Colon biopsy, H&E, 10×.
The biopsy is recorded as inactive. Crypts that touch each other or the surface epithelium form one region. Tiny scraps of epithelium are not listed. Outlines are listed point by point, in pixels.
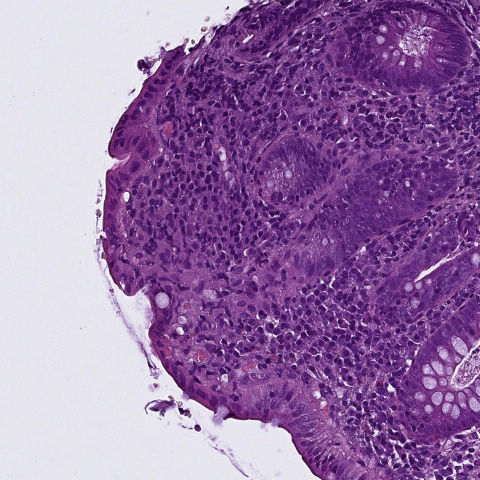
Epithelium:
171,50 119,120 108,147 117,161 106,177 102,245 111,277 126,295 142,295 149,302 152,351 187,398 200,403 221,421 250,420 283,428 307,467 320,479 381,479 360,468 343,450 322,401 302,387 284,381 241,382 236,377 224,386 207,388 199,384 170,339 170,324 184,294 182,276 173,270 130,262 124,237 127,195 138,186 139,174 159,153 157,111 184,55 180,48
316,0 285,0 243,15 232,26 229,42 238,55 255,57 305,22
336,36 333,56 343,74 407,92 438,91 466,66 471,50 457,18 412,0 381,1
289,136 263,158 252,175 251,194 256,200 294,209 321,196 338,179 342,166 335,155 308,138
456,173 436,162 408,157 367,158 323,201 300,239 279,254 277,264 306,279 333,271 372,236 442,201 456,188
479,205 458,215 375,289 372,297 382,317 392,323 408,321 479,271
479,291 426,343 398,390 398,419 405,432 421,443 444,440 479,425 479,374 463,387 455,378 479,342
Epithelium makes up about 40% of the tissue, in 7 regions, 5 cut by the border.